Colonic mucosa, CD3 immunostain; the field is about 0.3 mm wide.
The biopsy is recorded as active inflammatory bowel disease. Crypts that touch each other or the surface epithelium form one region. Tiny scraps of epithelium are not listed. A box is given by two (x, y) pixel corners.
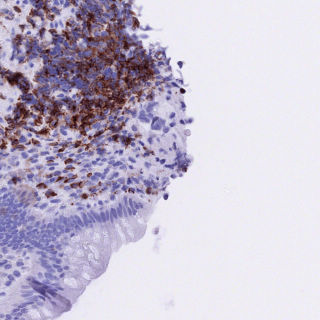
Epithelium makes up about 25% of the tissue, in 1 region, 1 cut by the border.
Epithelium:
(0, 186)-(154, 319)